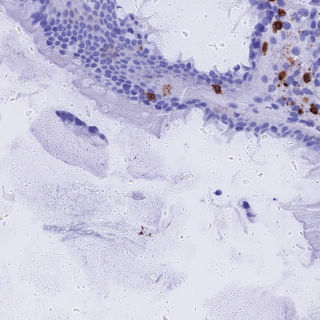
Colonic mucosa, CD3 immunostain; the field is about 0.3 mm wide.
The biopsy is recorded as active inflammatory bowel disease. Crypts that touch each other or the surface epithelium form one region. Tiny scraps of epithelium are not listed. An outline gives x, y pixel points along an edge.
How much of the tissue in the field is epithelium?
About 55%.
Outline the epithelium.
0,0 6,17 31,39 37,53 62,70 71,87 102,116 160,138 171,125 178,126 176,120 187,124 198,110 202,126 213,125 226,143 238,133 258,142 268,136 286,139 287,151 307,168 305,178 319,180 319,135 240,104 260,76 276,16 271,1 234,0 238,6 247,4 247,63 205,71 192,57 169,59 163,54 161,33 168,29 153,26 153,14 143,15 149,0 142,0 136,12 126,12 117,0
33,124 35,127 61,127 97,150 102,150 109,144 105,133 96,125 68,109 52,108
301,197 298,199 296,220 301,225 302,235 312,258 319,261 319,199 306,201